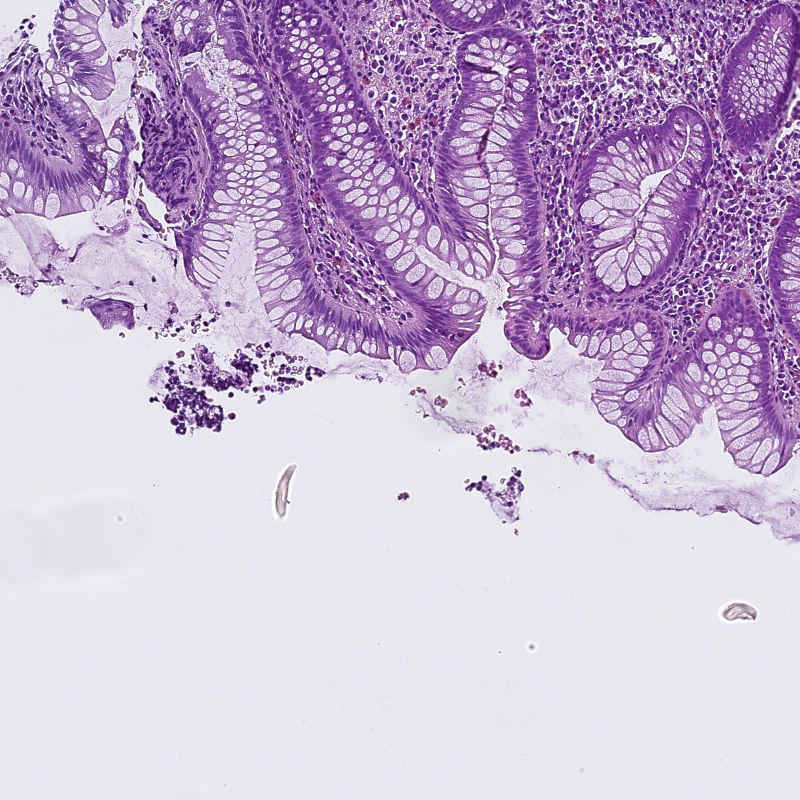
Colonic mucosa, H&E; the field is about 0.7 mm wide.
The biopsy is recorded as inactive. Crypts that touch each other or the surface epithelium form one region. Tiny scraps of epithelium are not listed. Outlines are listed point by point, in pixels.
Epithelium:
(135, 0) (63, 1) (49, 34) (40, 82) (73, 156) (67, 161) (50, 158) (20, 127) (0, 120) (0, 217) (8, 217) (12, 211) (44, 217) (51, 197) (59, 203) (58, 216) (82, 212) (85, 199) (115, 202) (127, 196) (134, 133) (120, 121) (106, 132) (85, 97) (103, 101) (115, 90) (117, 68) (102, 40) (99, 22) (107, 12) (112, 27) (122, 27) (131, 14) (128, 5)
(158, 21) (210, 154) (201, 217) (179, 242) (190, 288) (215, 285) (246, 218) (257, 233) (257, 265) (279, 293) (292, 333) (328, 351) (353, 346) (408, 373) (432, 371) (477, 332) (486, 308) (480, 292) (426, 264) (416, 252) (424, 248) (469, 277) (496, 272) (508, 284) (504, 334) (519, 354) (544, 357) (554, 328) (575, 347) (584, 342) (584, 355) (606, 365) (593, 389) (597, 406) (638, 447) (676, 447) (714, 406) (738, 468) (770, 476) (792, 458) (799, 431) (776, 401) (770, 345) (744, 290) (718, 300) (690, 347) (651, 386) (668, 340) (656, 316) (547, 310) (544, 210) (529, 158) (539, 123) (537, 60) (523, 35) (495, 24) (522, 0) (428, 0) (446, 25) (477, 31) (456, 54) (461, 93) (437, 146) (435, 204) (403, 173) (332, 25) (309, 0) (277, 0) (268, 18) (282, 77) (310, 126) (318, 185) (414, 309) (414, 321) (402, 325) (359, 314) (321, 288) (283, 123) (238, 3) (179, 0)
(691, 107) (677, 106) (659, 125) (618, 131) (586, 158) (574, 212) (591, 299) (610, 302) (646, 288) (686, 242) (714, 160) (707, 122)
(786, 4) (772, 6) (756, 20) (723, 70) (719, 115) (727, 138) (744, 154) (776, 132) (794, 88) (799, 17)
(799, 193) (788, 203) (768, 257) (769, 285) (780, 320) (799, 348)
(84, 302) (85, 307) (103, 327) (124, 324) (131, 329) (135, 326) (135, 306) (129, 301) (99, 299) (90, 295)
Epithelium makes up about 50% of the tissue, in 6 regions, 4 cut by the border.